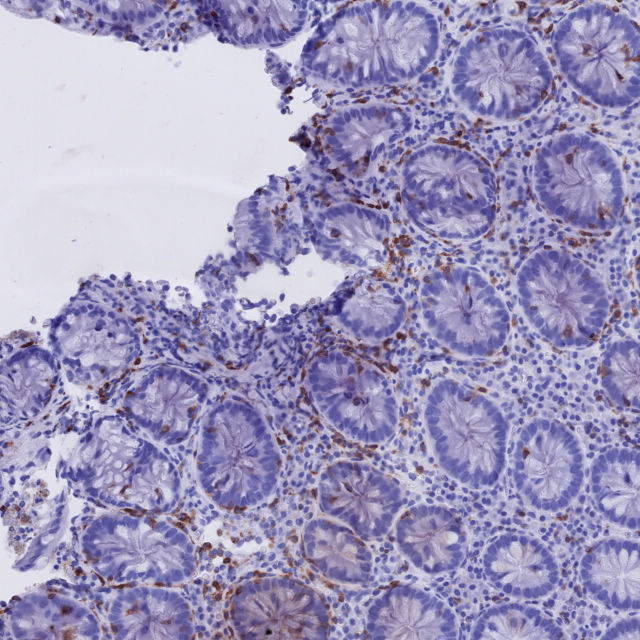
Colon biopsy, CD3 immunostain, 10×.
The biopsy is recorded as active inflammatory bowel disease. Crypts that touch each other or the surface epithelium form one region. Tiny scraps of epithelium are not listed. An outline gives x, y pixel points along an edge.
Epithelium:
78,0 96,14 112,21 127,25 143,25 149,23 158,17 172,1
206,0 218,29 241,48 291,41 304,29 309,0
438,23 429,10 414,3 374,0 344,6 306,42 302,61 312,75 330,85 407,82 435,58
404,110 369,105 340,112 325,132 330,156 353,176 365,175 382,153 410,132 412,119
490,29 460,50 453,68 454,92 476,114 516,120 546,98 553,74 541,51 525,34 514,29
579,9 555,34 553,48 561,70 595,103 627,106 639,98 639,26 606,4
277,176 271,176 264,186 258,187 236,206 232,217 233,254 228,266 239,278 246,279 273,261 275,225 271,205 282,192 282,183
319,214 310,234 325,259 349,268 376,269 383,262 382,245 391,236 387,218 352,204 332,207
407,157 405,210 418,227 443,239 472,240 494,226 495,177 485,162 454,145 428,145
538,253 522,268 517,280 520,304 529,321 543,337 560,347 588,345 600,334 608,315 606,288 596,274 569,254 552,249
551,140 538,152 534,168 545,209 578,228 615,227 623,218 626,196 622,172 607,146 583,134
31,347 20,350 0,365 0,400 14,412 38,414 51,401 60,382 60,370 47,351
64,309 53,320 49,339 79,383 98,383 129,372 140,352 140,337 128,320 93,303
160,367 128,392 123,409 156,438 175,444 188,438 197,414 211,399 197,377 178,368
318,356 307,372 307,383 330,421 365,443 389,439 397,427 397,403 389,380 341,352
333,295 335,316 360,339 387,337 405,318 406,306 397,290 376,275 361,274
428,275 420,304 437,338 466,356 495,354 506,341 510,319 493,286 471,269 442,268
443,380 428,397 426,427 440,466 471,487 491,486 506,464 508,424 487,397
616,341 604,353 600,364 601,382 615,403 639,410 639,342
64,490 54,496 47,512 47,522 34,541 13,561 10,567 19,573 34,571 45,558 56,553 67,526 68,497
57,463 62,475 81,483 94,500 118,509 165,513 179,499 177,465 116,415 92,423 76,448
226,401 206,417 197,471 201,487 217,505 243,511 274,491 281,457 258,410 246,402
331,463 320,479 319,504 348,526 326,519 310,523 303,535 304,556 327,577 362,584 371,578 372,554 350,529 365,537 384,534 404,507 404,500 392,480 373,468 347,461
403,514 396,533 401,552 428,574 454,571 466,547 466,532 459,518 444,506 428,504
536,420 517,440 513,481 534,508 557,511 576,497 583,484 583,453 577,438 562,424
613,449 593,465 591,488 595,501 613,523 639,529 639,452
9,611 16,639 100,638 99,622 91,612 54,593 28,594
96,519 82,538 82,550 101,574 121,585 109,612 115,638 191,639 193,612 185,599 159,587 129,586 132,581 179,583 192,577 197,556 191,540 151,517
230,600 230,618 241,639 330,638 330,609 325,599 288,577 253,580 240,586
367,613 371,639 458,639 452,611 434,596 407,584 387,591
471,639 566,639 551,619 536,609 515,603 488,609 481,615
488,548 483,562 485,573 496,588 510,596 536,599 551,593 559,581 554,557 536,539 509,533
589,547 580,567 584,586 605,606 639,610 639,544 604,540
639,619 624,620 615,624 601,639 639,639
Epithelium makes up about 50% of the tissue, in 34 regions, 14 cut by the border.